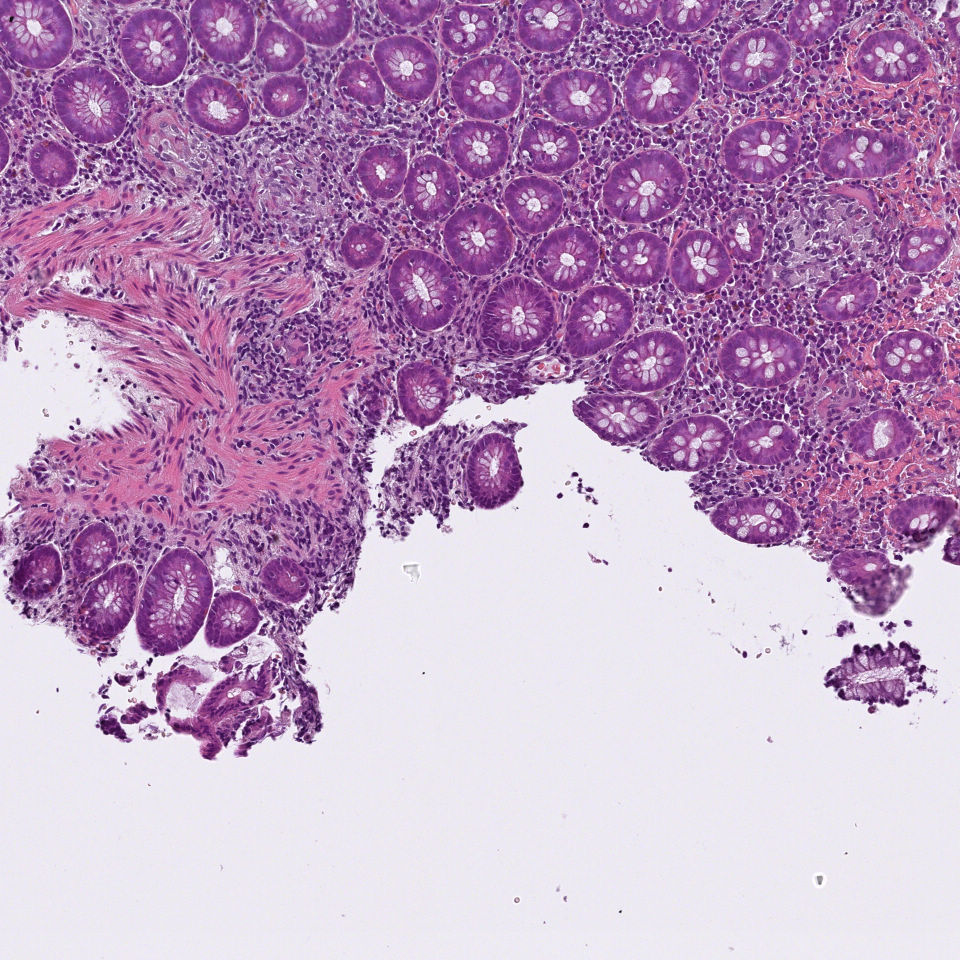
Colon biopsy, H&E, 10×.
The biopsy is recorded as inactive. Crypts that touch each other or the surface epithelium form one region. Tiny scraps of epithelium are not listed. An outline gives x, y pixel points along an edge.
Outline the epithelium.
0,1 0,40 13,59 41,70 57,65 68,55 74,31 57,0
66,73 53,90 62,123 90,144 113,141 123,131 130,113 130,100 123,86 98,66 80,66
147,9 138,12 127,23 120,48 125,62 137,77 160,86 182,73 189,46 186,32 176,16 166,10
197,81 186,96 186,106 194,122 222,137 240,132 250,118 250,107 243,95 217,77
197,0 190,13 190,23 202,48 211,57 229,64 243,59 251,50 256,32 256,19 243,0
350,0 271,0 287,27 273,22 266,25 258,38 256,54 269,71 277,74 262,89 263,103 273,116 288,117 305,104 306,84 298,76 286,74 303,58 301,38 323,47 338,44 353,22
437,58 416,38 389,38 376,47 375,66 364,61 348,64 340,74 338,85 343,94 367,106 384,99 384,84 399,97 417,102 425,99 435,87 439,74
377,0 382,12 392,21 403,26 413,26 423,22 432,15 440,4 440,0
498,0 459,0 461,3 446,15 441,24 441,37 445,45 458,55 474,53 488,46 496,34 495,15 487,5
495,55 470,61 451,83 457,105 473,120 464,122 450,135 450,150 462,170 476,179 494,175 506,163 510,152 508,136 491,122 512,114 522,96 517,69
523,5 518,34 527,46 551,52 569,44 578,34 582,15 573,0 528,0
533,121 524,132 520,146 530,166 549,175 570,169 578,161 580,153 573,132 551,121
554,76 543,92 543,105 552,116 579,127 595,127 606,121 614,106 607,80 581,69
604,9 612,21 626,27 644,25 659,15 670,28 689,33 706,26 722,0 605,0
676,51 642,59 629,74 625,102 637,119 651,125 666,123 681,116 695,100 700,87 697,69
769,29 746,33 726,50 720,70 733,88 745,93 760,90 776,81 787,68 791,58 790,49 778,34
782,121 762,119 737,129 723,148 728,169 742,180 757,184 785,173 794,164 799,141 795,131
846,0 801,0 788,24 791,38 804,47 827,40 843,22
856,59 858,71 863,76 883,85 909,83 923,75 931,62 921,43 899,30 883,30 871,35 860,48
950,0 942,15 942,19 955,48 956,76 953,91 953,106 956,112 957,126 952,138 952,149 954,160 959,166 959,0
38,144 30,153 32,173 44,185 53,188 66,186 75,176 78,168 73,154 54,142
364,224 353,226 342,240 340,253 346,264 357,270 372,266 379,259 384,248 383,241 377,233
358,163 360,180 369,195 389,200 402,192 412,213 424,221 435,221 447,214 460,195 455,175 446,163 433,156 417,159 409,167 399,148 380,145 370,149
409,250 391,269 390,294 414,326 432,330 445,325 453,316 460,301 460,289 442,259 423,250
477,204 460,209 444,229 444,243 462,269 474,275 486,275 509,259 514,240 501,215 489,206
523,177 507,188 505,203 518,226 535,234 549,229 557,221 563,209 563,197 552,182 537,177
578,227 555,231 541,244 536,254 536,269 546,283 563,292 573,291 594,275 600,258 600,249 595,239
671,155 659,150 639,153 615,168 603,191 603,201 613,216 643,224 663,217 679,204 687,178
619,238 611,251 611,268 620,280 635,287 645,287 663,276 667,267 668,249 662,240 644,232 633,232
752,212 740,209 732,213 718,233 691,231 673,251 670,273 682,291 693,295 712,291 728,278 733,259 750,262 759,257 766,233
820,153 821,166 829,175 839,179 871,179 897,172 909,159 912,148 897,135 853,128 833,136
953,233 934,223 911,228 901,238 899,256 902,266 916,273 935,269 949,254 955,237
419,361 400,372 397,390 402,411 407,419 415,425 426,427 437,422 446,412 451,402 451,392 447,379 435,366
522,277 511,277 499,284 487,299 479,320 483,343 504,357 540,346 557,323 552,299 541,286
620,289 597,286 586,291 573,305 564,337 572,355 578,358 595,355 620,340 631,327 632,302
667,331 645,333 617,353 610,375 627,395 595,393 576,406 576,415 600,438 615,445 628,445 644,439 659,425 658,407 643,394 662,389 677,379 686,358 682,342
723,347 720,365 725,375 759,388 791,381 805,362 805,352 798,339 769,326 750,327 733,336
874,281 865,273 844,277 824,294 818,303 818,310 834,322 859,317 876,298
915,330 892,335 877,350 877,365 887,377 907,384 938,373 944,359 939,342
498,433 484,436 473,446 465,473 465,485 472,499 486,509 508,503 524,482 514,444
652,454 670,469 695,472 720,462 732,446 740,459 771,466 790,458 798,440 789,427 770,419 757,419 733,436 720,419 697,415 673,425 657,441
712,515 714,525 724,534 759,546 781,544 793,536 799,525 788,505 768,496 735,498 719,506
904,414 893,409 881,409 857,422 847,435 850,447 868,462 880,462 902,454 916,435 913,424
950,499 939,495 911,498 891,512 890,521 898,532 911,541 928,542 941,533 954,517 957,508
51,546 41,546 19,562 12,579 14,593 20,598 33,602 44,599 57,588 62,580 61,558
87,528 78,537 71,552 76,575 81,581 91,581 78,610 78,621 84,634 102,641 112,639 124,630 136,613 140,640 145,648 157,655 182,650 201,629 208,644 218,648 233,647 218,664 227,677 210,691 190,716 179,718 171,715 171,708 178,702 175,689 181,688 194,694 206,678 195,669 180,667 157,683 155,709 144,702 137,703 121,717 122,723 136,724 156,711 162,712 174,730 206,742 202,755 208,760 235,740 240,732 241,742 235,754 247,757 248,751 269,733 273,721 270,715 259,712 259,706 271,689 272,659 268,658 259,667 245,667 242,662 250,652 244,639 257,629 261,620 255,603 236,592 227,592 213,599 214,584 209,569 185,549 168,553 153,569 139,594 139,578 134,569 126,564 113,565 120,548 114,532 103,524
274,559 262,573 265,588 286,603 299,602 305,597 310,586 303,567 289,557
846,551 832,563 832,572 853,587 872,612 880,612 886,604 894,601 892,563 879,551
959,527 953,532 951,537 946,541 943,546 944,560 946,562 959,566
929,689 923,678 927,667 920,662 920,650 907,641 897,645 888,642 885,647 856,646 829,682 843,700 871,705 903,705 909,684 915,684 919,692
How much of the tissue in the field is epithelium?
About 35%.